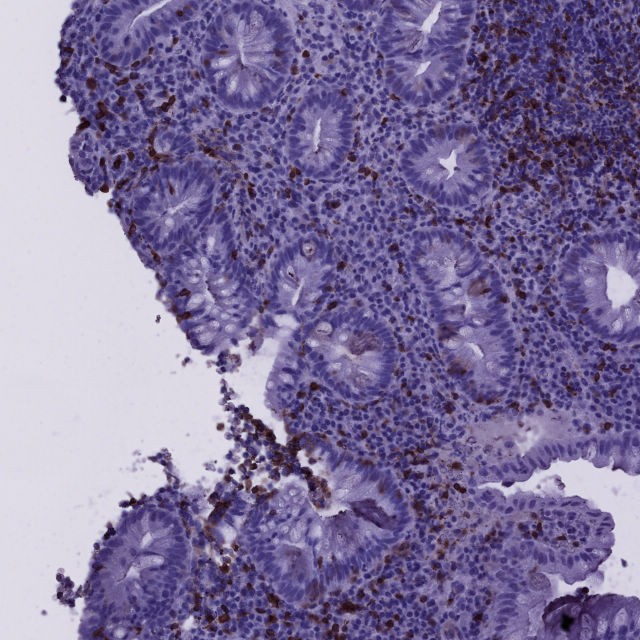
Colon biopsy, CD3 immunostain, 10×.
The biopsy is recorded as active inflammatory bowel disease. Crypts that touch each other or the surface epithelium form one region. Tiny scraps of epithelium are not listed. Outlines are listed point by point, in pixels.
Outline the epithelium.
104,61 129,65 190,20 208,0 113,1 97,32
250,0 220,13 207,30 201,57 211,90 234,110 256,110 270,102 286,82 294,59 295,38 288,22 278,12
337,88 311,90 297,108 288,131 289,159 300,173 322,180 336,172 351,150 356,112 347,95
389,0 375,35 385,83 414,106 438,103 460,78 476,0
417,135 400,158 408,182 442,205 467,208 476,204 492,181 486,144 476,130 449,124
154,129 145,146 163,164 136,187 131,220 165,253 161,284 192,347 214,354 236,346 254,319 256,337 275,339 282,329 276,318 289,316 297,325 281,341 264,397 275,418 283,417 308,368 345,399 370,402 381,396 397,365 387,320 356,306 319,313 337,276 336,251 314,235 301,238 277,257 266,291 253,293 245,286 247,271 231,219 214,206 213,167 197,156 191,138
419,232 409,260 431,307 448,373 475,402 494,403 515,379 520,357 501,277 456,232
589,235 565,258 558,275 566,306 601,338 639,341 639,239 623,231; excluding 610,267 624,271 637,285 634,296 618,308 613,307 607,295 607,275
176,517 148,506 127,512 111,528 85,582 79,639 164,639 189,557
301,433 299,450 311,466 324,465 330,499 344,509 321,516 304,490 288,483 269,492 233,495 226,500 224,521 235,533 232,546 248,554 282,596 294,603 312,603 361,571 371,570 403,536 410,512 402,490 387,472 322,436
639,436 626,432 622,436 541,439 527,451 515,453 508,461 491,465 469,479 468,494 492,517 517,520 535,511 567,508 580,513 594,531 589,545 581,550 552,550 527,541 505,550 488,578 493,598 490,639 639,639 639,599 631,596 586,598 555,611 539,627 530,624 532,610 552,594 553,573 572,584 590,577 612,554 616,523 610,512 577,494 519,491 505,496 496,488 478,487 488,482 508,487 547,470 552,463 578,459 596,468 639,475
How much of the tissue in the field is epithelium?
About 40%.